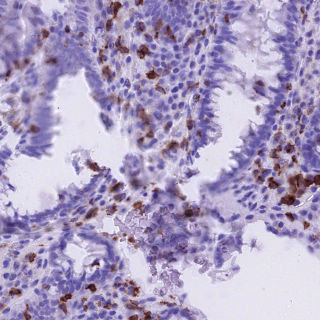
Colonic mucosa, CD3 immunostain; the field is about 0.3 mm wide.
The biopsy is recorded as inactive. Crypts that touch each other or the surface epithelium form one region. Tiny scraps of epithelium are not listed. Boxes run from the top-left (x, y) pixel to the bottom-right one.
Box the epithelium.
(0, 0) to (119, 237)
(138, 0) to (195, 46)
(186, 0) to (308, 195)
(301, 101) to (319, 169)
(9, 231) to (119, 319)
(214, 235) to (244, 269)
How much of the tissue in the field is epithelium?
About 40%.